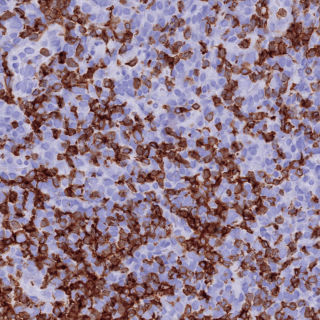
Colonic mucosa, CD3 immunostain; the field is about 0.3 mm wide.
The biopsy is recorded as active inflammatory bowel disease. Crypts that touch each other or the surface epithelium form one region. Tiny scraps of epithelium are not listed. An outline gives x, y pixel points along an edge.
There is no epithelium in this field.